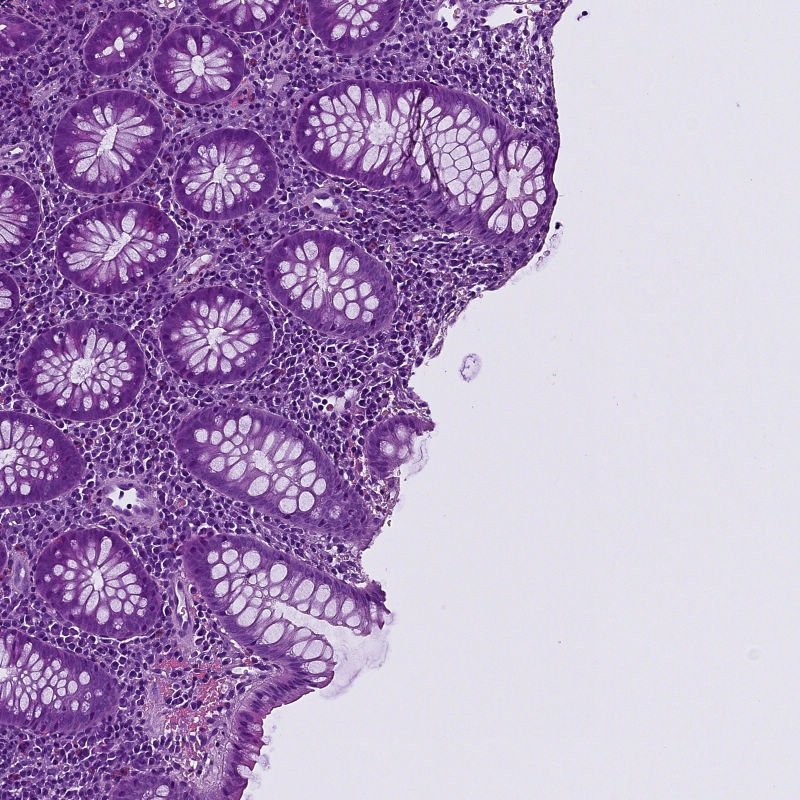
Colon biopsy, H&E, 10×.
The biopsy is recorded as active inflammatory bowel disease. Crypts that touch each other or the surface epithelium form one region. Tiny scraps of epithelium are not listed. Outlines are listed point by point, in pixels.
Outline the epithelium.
5,9 0,9 0,58 26,50 36,42 40,34 32,23
18,0 41,18 52,17 63,12 75,0
141,95 107,91 64,116 54,140 55,166 63,181 100,195 127,187 146,171 165,129 160,112
138,13 119,12 97,29 85,49 85,60 93,72 101,76 120,73 143,55 153,32
188,26 177,29 163,42 153,68 158,84 169,96 202,106 230,95 241,83 246,67 241,50 228,37 207,27
196,0 206,16 240,33 269,27 290,0
298,117 296,141 310,163 376,190 409,186 436,219 485,244 524,243 552,215 553,151 472,95 424,81 348,80 316,94
308,0 312,28 326,46 346,55 378,44 391,31 400,0
0,174 0,261 25,251 35,238 41,209 38,198 25,182
173,222 156,208 137,202 97,208 75,218 63,231 56,263 64,276 88,292 111,295 131,290 173,261 179,247
250,130 209,133 187,152 174,180 184,208 205,220 224,221 260,207 273,194 278,181 275,159
267,258 267,282 275,297 322,332 362,337 382,328 397,306 384,267 342,235 302,231
0,271 0,330 14,318 21,303 17,284 8,274
100,320 54,328 40,336 21,361 22,388 55,416 79,422 106,418 124,409 141,388 146,371 141,349 128,332
235,289 201,288 166,317 161,329 164,354 189,381 203,386 236,382 250,376 268,357 273,343 270,320 258,302
0,411 0,507 43,502 72,489 84,468 69,440 37,417
177,433 176,450 189,470 236,500 357,545 379,532 379,519 330,460 282,417 213,406 193,414
432,421 419,416 398,415 382,423 371,434 366,445 366,456 372,473 382,480 395,474 413,455 416,440 435,429
0,626 0,723 43,734 75,730 116,705 116,684 101,667
42,554 35,583 66,619 94,634 124,639 154,624 162,608 158,587 116,534 101,528 71,531
381,587 352,586 252,537 219,534 194,539 184,555 187,575 229,634 251,652 275,662 278,671 242,702 216,785 201,788 152,772 124,781 111,799 241,799 261,754 266,717 328,686 335,674 338,653 334,646 312,631 302,635 303,628 278,617 273,605 286,605 367,635 385,621 386,595
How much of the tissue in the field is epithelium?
About 50%.